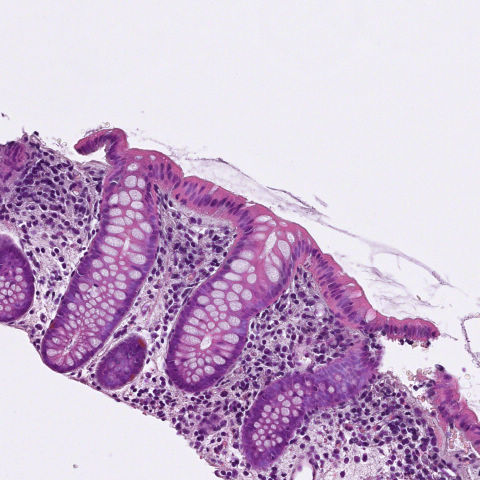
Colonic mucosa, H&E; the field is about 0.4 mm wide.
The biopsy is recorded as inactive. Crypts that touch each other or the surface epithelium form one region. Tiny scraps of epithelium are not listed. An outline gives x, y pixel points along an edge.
Epithelium:
(4, 240) (0, 244) (0, 323) (8, 324) (23, 317) (32, 306) (36, 281) (22, 251)
(24, 143) (14, 141) (0, 145) (0, 207) (27, 162) (29, 149)
(76, 145) (83, 156) (104, 151) (106, 180) (97, 233) (41, 343) (42, 359) (53, 371) (67, 374) (83, 368) (130, 311) (158, 254) (159, 191) (188, 210) (229, 223) (235, 231) (226, 260) (184, 305) (169, 338) (165, 370) (178, 389) (196, 394) (218, 383) (243, 352) (252, 319) (281, 295) (300, 269) (339, 318) (362, 335) (361, 343) (338, 359) (289, 374) (259, 395) (242, 430) (241, 450) (252, 468) (272, 466) (304, 422) (366, 388) (381, 360) (381, 337) (430, 345) (441, 336) (428, 319) (400, 319) (375, 309) (360, 284) (305, 228) (206, 179) (185, 175) (158, 151) (130, 147) (123, 131) (98, 131)
(139, 338) (130, 337) (115, 346) (102, 359) (96, 370) (96, 379) (103, 387) (110, 390) (120, 389) (140, 373) (146, 349)
(439, 365) (429, 383) (427, 395) (441, 423) (458, 431) (479, 455) (478, 416) (461, 395) (456, 379)
Epithelium makes up about 45% of the tissue, in 5 regions, 3 cut by the border.